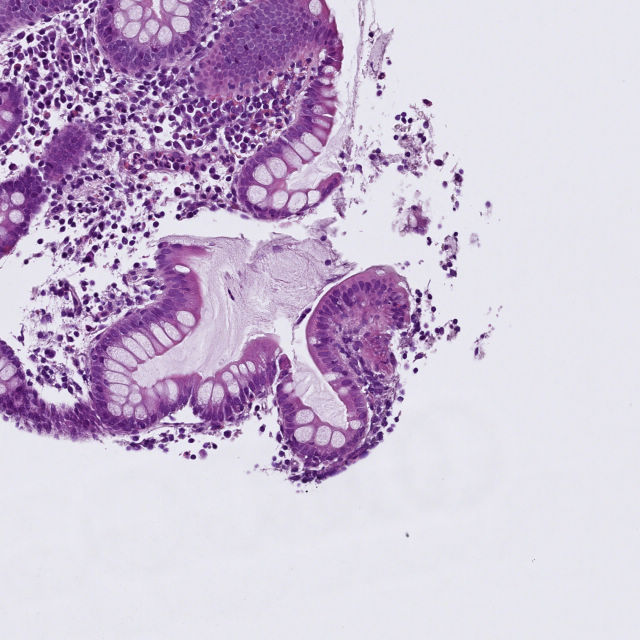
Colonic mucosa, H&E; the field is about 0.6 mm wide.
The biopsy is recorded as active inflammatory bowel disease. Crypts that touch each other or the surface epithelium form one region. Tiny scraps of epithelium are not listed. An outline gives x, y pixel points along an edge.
Epithelium:
83,126 67,124 55,135 37,167 0,184 0,260 14,249 46,199 45,185 74,167 86,153 91,136
10,83 0,83 0,147 14,136 24,115 22,94
0,37 12,34 48,16 67,11 83,0 2,0 0,2
96,34 116,68 141,73 193,47 216,0 105,0
325,0 257,0 233,17 200,63 200,86 225,94 258,84 301,55 314,62 295,123 258,152 238,178 240,201 267,221 312,214 343,180 336,172 314,186 290,186 292,176 327,144 336,120 344,45
0,338 0,410 30,421 41,433 79,440 105,426 132,435 187,406 206,423 221,425 232,421 275,384 284,436 292,451 308,463 333,464 360,443 369,424 367,403 342,360 338,334 349,320 363,313 381,317 393,331 404,329 411,318 411,302 402,277 387,266 374,266 334,286 309,318 304,330 308,353 343,405 344,425 324,420 305,403 290,359 270,337 251,341 236,361 210,376 172,374 150,386 138,382 135,374 142,365 169,352 199,325 204,299 194,261 208,250 200,243 165,240 159,245 156,264 164,291 152,305 115,323 90,353 86,400 59,406 42,400 27,384 19,358
Epithelium makes up about 35% of the tissue, in 6 regions, 6 cut by the border.